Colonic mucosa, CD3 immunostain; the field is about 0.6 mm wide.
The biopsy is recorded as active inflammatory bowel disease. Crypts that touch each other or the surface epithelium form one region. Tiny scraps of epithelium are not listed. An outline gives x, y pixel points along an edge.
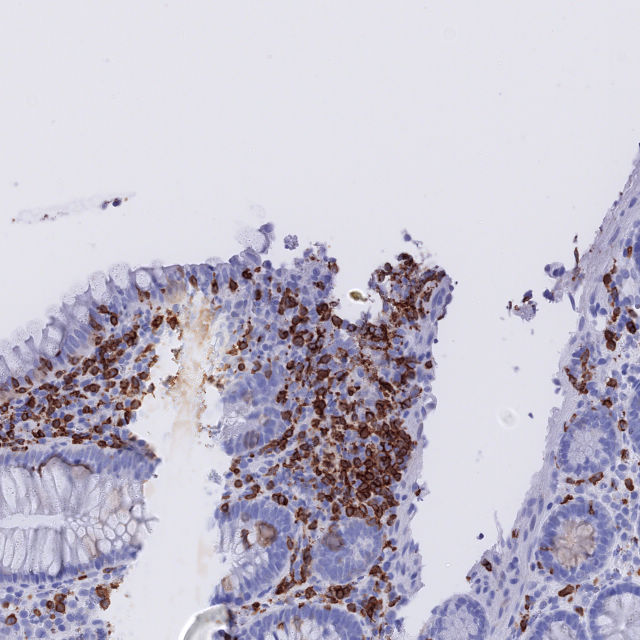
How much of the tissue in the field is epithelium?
About 35%.
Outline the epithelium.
275,226 270,222 257,229 259,241 247,244 226,261 128,268 123,277 119,273 104,275 101,292 90,282 61,304 38,336 30,336 22,344 14,345 8,354 0,354 0,401 76,364 110,328 118,326 138,306 224,298 244,290 255,280 263,264 262,257 272,248
275,360 243,375 220,398 222,417 209,436 225,455 253,452 279,435 281,413 276,402 286,373
155,452 89,444 0,453 0,588 53,585 136,560 143,531 157,521 145,502 160,463
283,508 263,499 241,498 215,511 220,542 229,545 235,559 230,572 214,588 212,605 240,606 284,571 295,546 295,527
596,502 582,501 564,506 544,523 539,554 544,567 556,580 575,583 594,575 606,564 615,528 606,509
603,410 583,412 564,427 557,446 557,463 564,472 582,478 598,476 615,460 620,448 613,421
639,388 628,409 628,432 639,453
366,639 352,615 308,603 272,612 225,639
380,524 364,519 344,519 332,525 313,554 317,573 325,580 346,582 364,573 379,557 386,542 386,534
487,611 480,601 468,594 452,596 437,608 422,639 488,639
527,639 588,638 585,628 576,615 566,611 557,611 544,616
638,585 621,583 598,596 588,615 592,639 639,639